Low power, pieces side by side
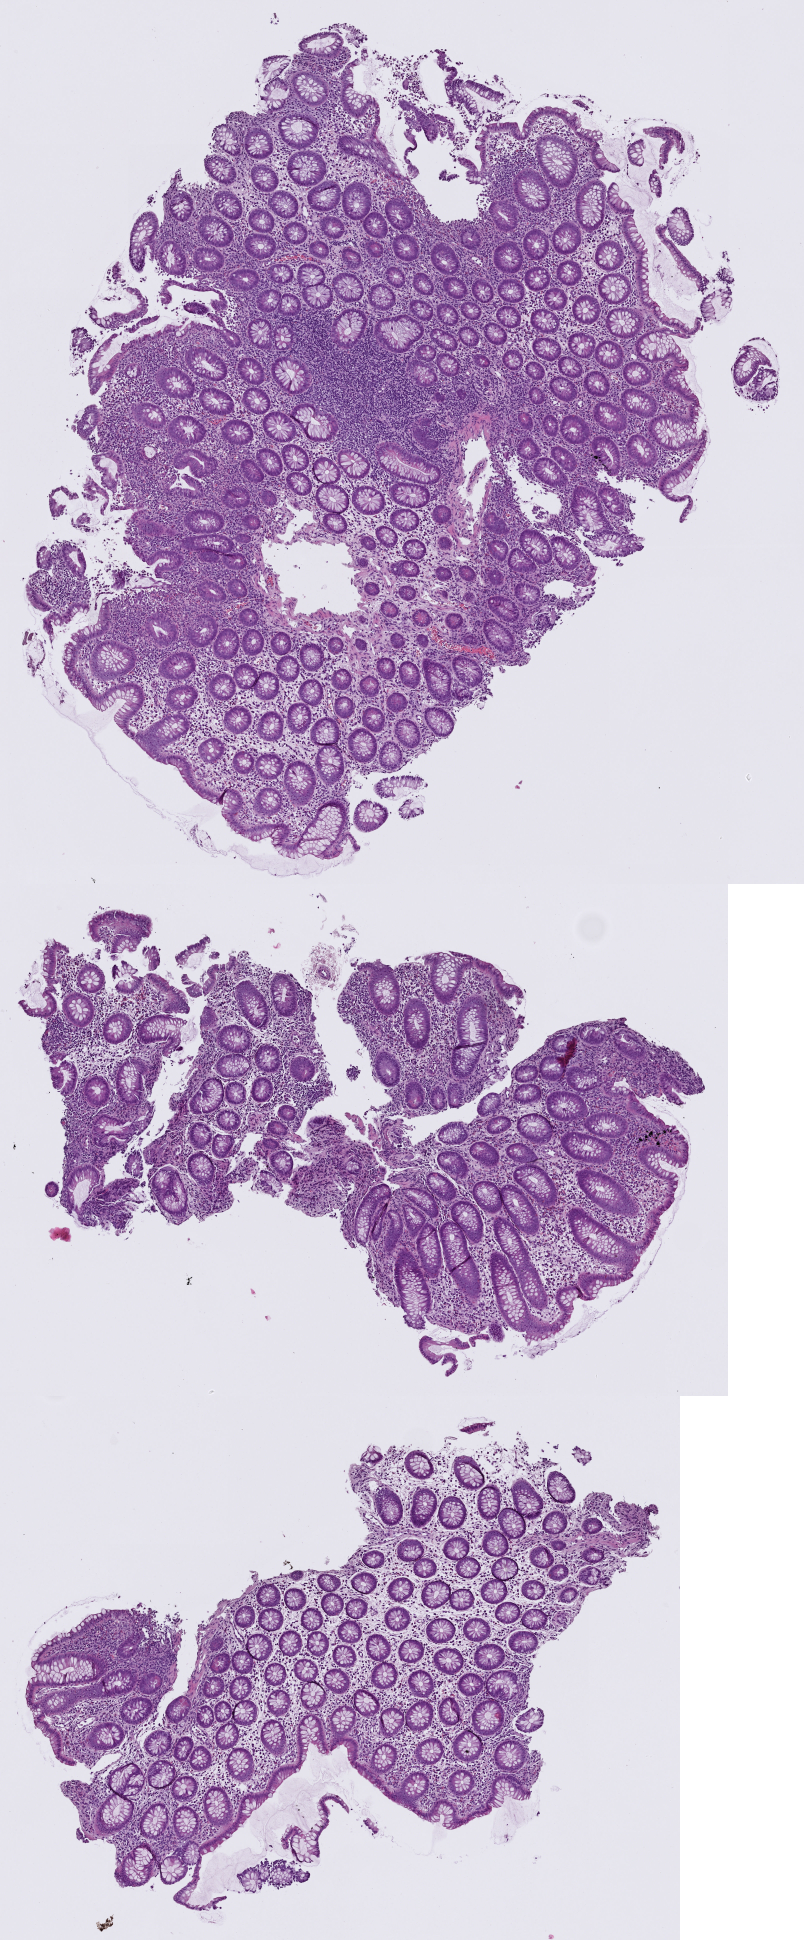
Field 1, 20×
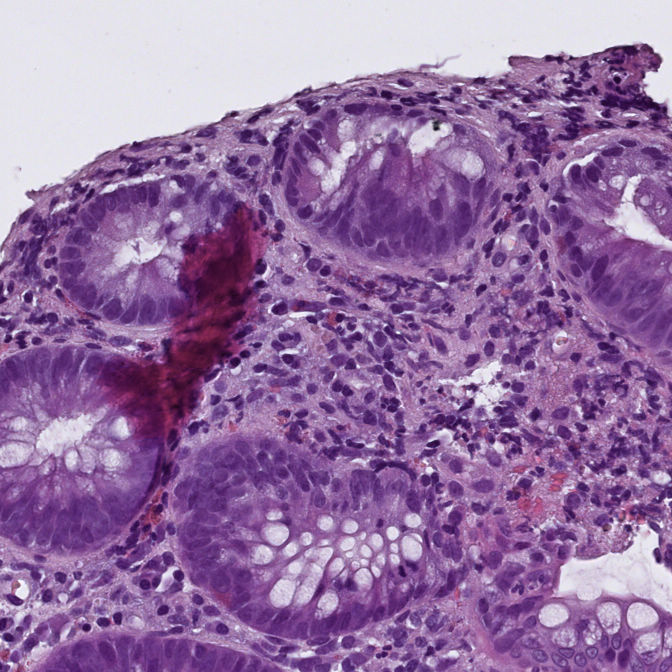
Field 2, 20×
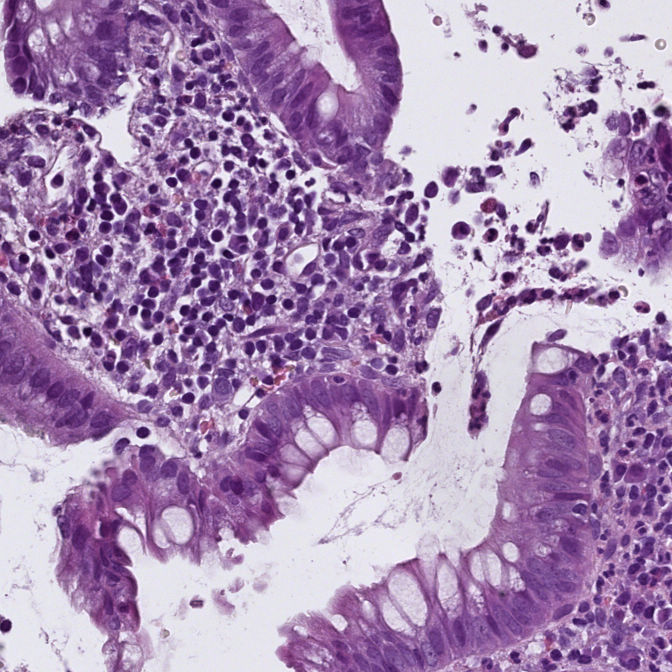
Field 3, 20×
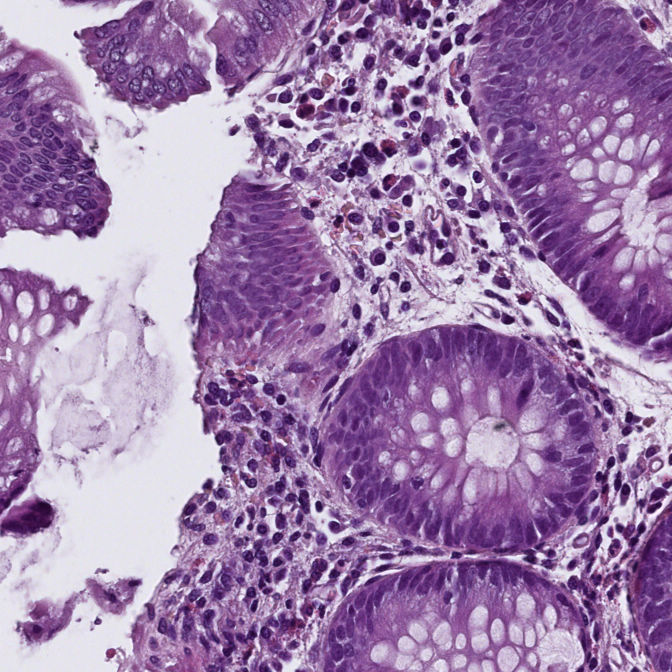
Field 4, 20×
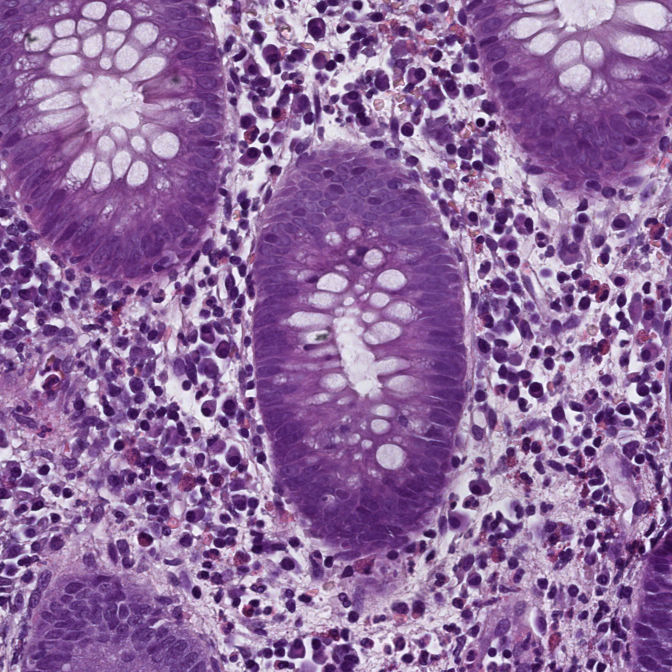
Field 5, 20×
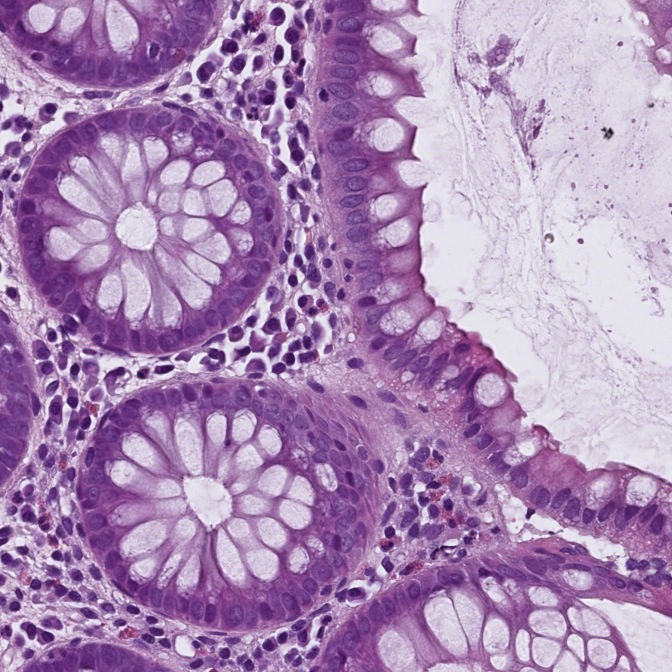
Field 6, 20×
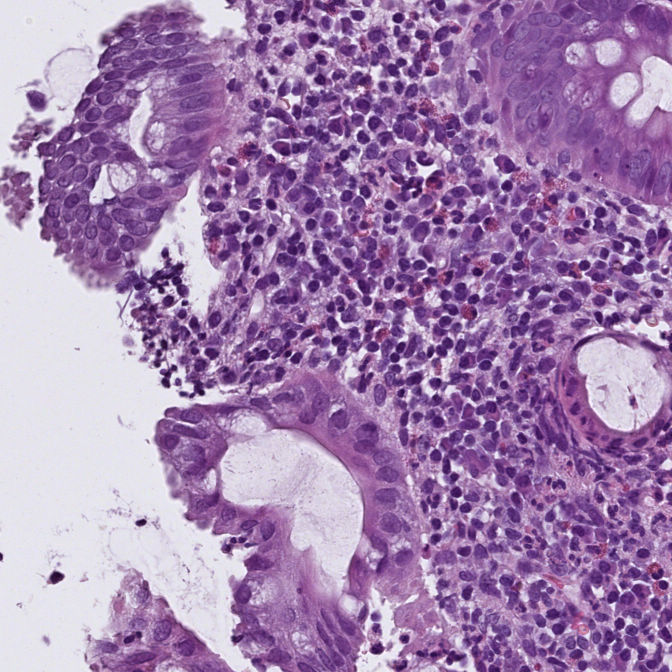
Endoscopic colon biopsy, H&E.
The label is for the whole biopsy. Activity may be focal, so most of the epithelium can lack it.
Active colitis: neutrophils are present within the epithelium.